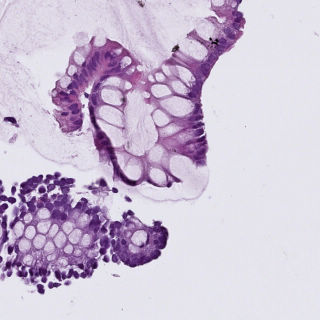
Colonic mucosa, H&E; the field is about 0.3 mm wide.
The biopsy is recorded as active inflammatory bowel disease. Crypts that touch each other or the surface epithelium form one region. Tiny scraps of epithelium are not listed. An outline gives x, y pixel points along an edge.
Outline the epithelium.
(243, 0) (208, 0) (212, 14) (206, 20) (212, 35) (205, 38) (193, 31) (189, 36) (204, 50) (200, 58) (177, 47) (158, 66) (144, 70) (116, 41) (98, 44) (92, 38) (78, 46) (52, 93) (60, 129) (70, 136) (82, 131) (82, 94) (91, 86) (88, 111) (94, 144) (116, 179) (131, 187) (164, 188) (178, 180) (171, 168) (173, 158) (201, 167) (209, 148) (203, 84) (243, 34) (246, 21) (239, 9); excluding (102, 110) (113, 109) (124, 115) (129, 105) (129, 96) (142, 94) (144, 102) (152, 107) (152, 112) (160, 113) (166, 119) (163, 124) (154, 125) (157, 132) (155, 142) (162, 151) (161, 158) (154, 160) (148, 151) (135, 154) (122, 145) (115, 145) (103, 129) (106, 121)
(0, 191) (0, 255) (6, 249) (26, 278) (89, 276) (109, 249) (116, 261) (134, 268) (157, 259) (167, 244) (164, 227) (134, 218) (116, 221) (107, 231) (97, 208) (67, 194) (25, 203) (9, 219)
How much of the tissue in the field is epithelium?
About 60%.